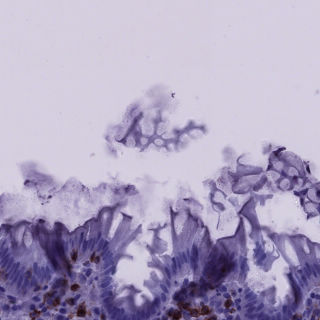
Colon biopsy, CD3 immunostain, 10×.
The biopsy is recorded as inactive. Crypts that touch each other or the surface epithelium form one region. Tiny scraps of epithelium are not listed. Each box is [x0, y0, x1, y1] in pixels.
Epithelium makes up about 60% of the tissue, in 1 region, 1 cut by the border.
Epithelium:
[0, 144, 319, 319]